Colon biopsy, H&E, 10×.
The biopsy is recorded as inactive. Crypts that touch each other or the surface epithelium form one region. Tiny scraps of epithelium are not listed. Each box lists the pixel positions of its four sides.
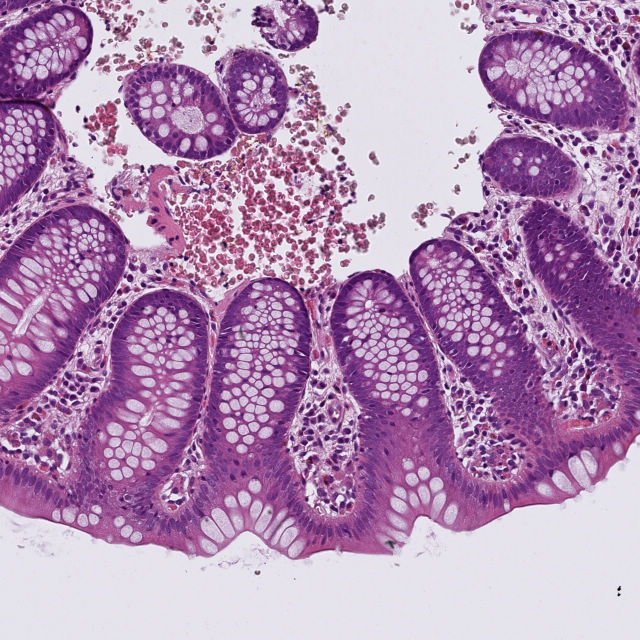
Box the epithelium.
left=0, top=5, right=94, bottom=216
left=124, top=50, right=290, bottom=162
left=251, top=0, right=319, bottom=53
left=478, top=29, right=629, bottom=133
left=0, top=203, right=639, bottom=560
left=0, top=203, right=130, bottom=423
left=483, top=136, right=580, bottom=198
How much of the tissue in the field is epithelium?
About 60%.